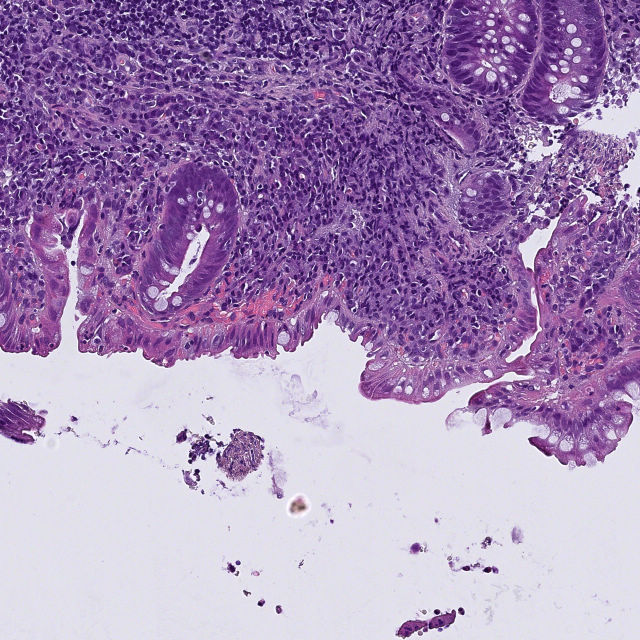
Colon biopsy, H&E, 10×.
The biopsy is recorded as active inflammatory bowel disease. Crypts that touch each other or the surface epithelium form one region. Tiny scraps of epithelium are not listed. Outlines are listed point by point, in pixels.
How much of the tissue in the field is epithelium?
About 30%.
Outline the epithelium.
(395, 76) (399, 88) (419, 101) (433, 119) (462, 143) (467, 153) (480, 158) (496, 150) (498, 141) (495, 135) (456, 99) (403, 73)
(454, 1) (444, 60) (457, 84) (492, 97) (514, 91) (540, 36) (541, 50) (521, 100) (526, 113) (557, 127) (595, 103) (608, 58) (604, 20) (595, 0) (542, 0) (541, 19) (533, 0)
(0, 262) (0, 347) (12, 354) (30, 352) (42, 356) (53, 350) (60, 340) (61, 319) (71, 292) (66, 250) (81, 224) (76, 262) (81, 287) (76, 307) (85, 318) (77, 329) (76, 340) (82, 354) (108, 356) (122, 349) (140, 349) (146, 358) (166, 367) (178, 360) (221, 353) (238, 359) (266, 356) (275, 360) (280, 353) (279, 346) (293, 353) (310, 340) (324, 316) (336, 313) (340, 327) (353, 340) (360, 339) (369, 348) (369, 360) (360, 377) (360, 390) (367, 398) (419, 405) (434, 403) (453, 389) (476, 382) (489, 383) (487, 389) (471, 398) (471, 409) (490, 414) (508, 411) (511, 423) (529, 422) (543, 427) (546, 435) (533, 437) (532, 444) (565, 464) (580, 463) (587, 458) (601, 460) (613, 451) (627, 434) (634, 418) (634, 402) (639, 398) (639, 254) (618, 284) (617, 294) (629, 330) (621, 363) (571, 394) (543, 399) (557, 375) (560, 355) (552, 273) (563, 247) (586, 229) (588, 199) (584, 194) (564, 210) (545, 246) (536, 252) (532, 268) (526, 267) (518, 254) (510, 257) (516, 311) (501, 336) (480, 340) (460, 358) (440, 358) (425, 366) (398, 364) (375, 324) (352, 317) (330, 298) (312, 306) (295, 320) (184, 324) (166, 328) (136, 322) (99, 286) (101, 215) (95, 191) (77, 200) (68, 196) (56, 203) (47, 202) (35, 210) (30, 243) (46, 281) (46, 303) (37, 320) (18, 312) (18, 296)
(217, 168) (187, 164) (176, 176) (137, 285) (152, 320) (181, 315) (206, 298) (235, 243) (239, 199); excluding (204, 225) (210, 236) (203, 248) (198, 265) (186, 277) (184, 283) (180, 285) (176, 291) (172, 292) (168, 297) (166, 297) (165, 294) (167, 289) (178, 274) (172, 273) (171, 270) (180, 269) (186, 250) (191, 241) (187, 237) (187, 234) (191, 233) (194, 235) (196, 232) (199, 232)
(474, 171) (462, 181) (459, 214) (469, 229) (482, 235) (496, 230) (507, 220) (511, 193) (497, 173)
(0, 406) (0, 433) (21, 443) (31, 442) (32, 438) (27, 433) (33, 429) (39, 429) (44, 423) (43, 418) (36, 416) (24, 402) (9, 401)